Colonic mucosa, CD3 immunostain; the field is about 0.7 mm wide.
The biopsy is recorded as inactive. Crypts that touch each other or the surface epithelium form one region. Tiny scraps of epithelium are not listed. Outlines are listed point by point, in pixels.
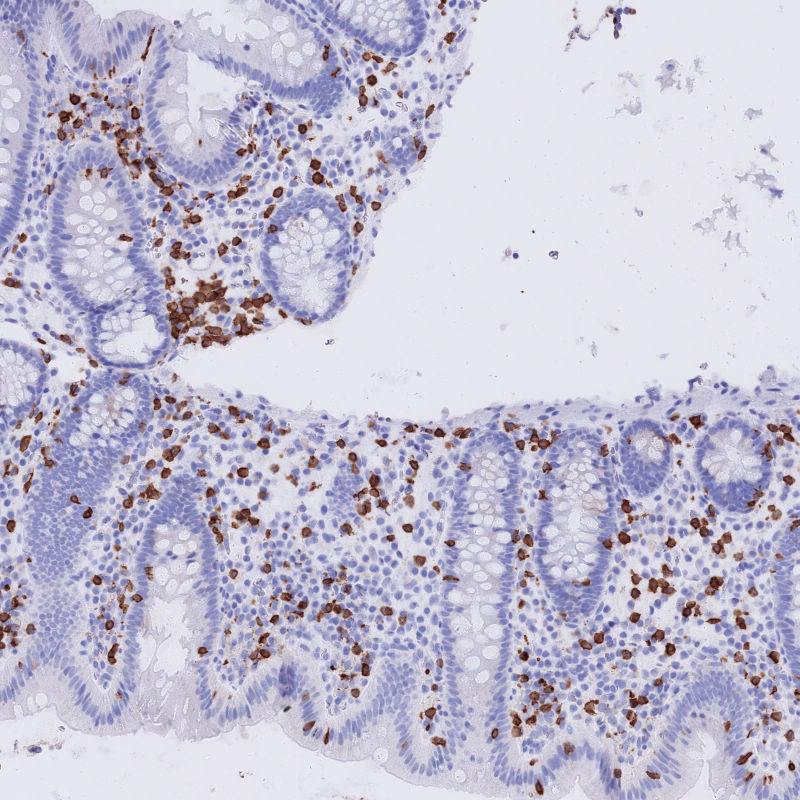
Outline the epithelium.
0,258 23,220 42,124 49,45 75,73 93,81 117,78 141,62 143,121 155,155 181,180 213,189 243,164 248,118 258,100 243,94 232,109 202,106 195,128 188,118 188,94 177,91 188,85 187,53 226,76 244,77 263,93 331,119 346,98 346,74 331,41 285,0 255,0 254,11 246,8 247,0 230,0 248,13 248,22 255,19 269,30 264,38 246,33 243,41 236,37 231,42 223,25 218,35 210,27 201,29 198,21 204,15 191,10 183,22 140,9 103,19 87,0 0,0 0,148 8,153 8,160 0,162
306,0 347,38 384,57 413,55 428,36 422,0
392,126 385,134 378,156 388,167 409,170 426,156 426,144 404,126
74,151 53,187 46,268 60,297 82,318 85,346 101,370 53,425 29,496 24,543 39,593 29,640 0,671 0,720 15,720 15,705 23,716 53,706 74,731 125,735 141,728 164,737 172,729 180,741 196,742 281,716 281,728 296,732 300,746 331,759 377,763 374,753 382,747 388,757 379,765 411,784 515,799 566,794 575,780 591,799 679,799 701,773 703,761 689,752 701,749 702,732 716,745 709,785 715,793 723,789 719,799 799,799 799,740 796,759 777,778 759,773 749,746 752,705 724,666 694,673 673,702 657,745 629,776 608,748 587,740 566,740 543,759 522,758 510,675 525,467 518,443 500,429 469,441 454,472 437,613 443,727 427,744 417,722 420,674 397,654 380,666 364,701 337,719 326,716 309,668 292,658 235,693 219,684 213,662 224,621 217,539 201,508 211,477 201,461 172,478 145,527 118,676 103,693 77,649 86,618 77,572 106,493 155,417 153,388 138,374 169,354 174,330 166,282 151,256 150,225 126,163 106,144; excluding 155,598 167,603 181,598 186,607 182,620 184,622 186,619 188,620 186,627 191,636 189,638 183,636 179,640 182,648 187,649 187,656 184,660 185,666 182,671 177,671 170,676 163,669 157,671 153,669 157,661 156,656 152,658 144,670 140,667 139,656 142,648 138,636 140,635 144,639 150,636 156,643 163,639 163,634 155,626 152,626 150,611 155,604; excluding 163,339 159,345 153,347 146,346 143,349 143,352 148,356 145,362 132,356 123,355 117,351 110,353 103,350 103,346 105,344 114,342 121,334 125,332 132,332 134,330 134,322 146,316 151,316 153,318 154,326 158,335
306,188 270,220 258,265 276,306 300,325 313,327 347,307 356,264 346,204; excluding 312,274 314,274 317,277 317,281 319,283 322,281 328,282 325,286 320,288 327,294 327,296 323,301 326,304 321,307 322,310 320,312 316,310 316,307 318,305 316,303 311,303 302,297 302,288 298,284 300,280 303,280 305,277 308,277
0,338 0,454 6,449 9,436 21,429 40,407 51,380 49,367 51,360 47,352 15,339
342,462 333,480 330,504 337,523 350,523 355,505 366,488 366,480 357,465
572,426 546,449 533,561 557,613 577,629 602,601 619,524 609,447 593,429
639,419 622,433 619,452 624,482 636,496 646,497 655,493 671,472 673,441 655,421
723,418 697,443 693,463 714,502 729,513 750,511 773,477 773,452 762,433 747,421
787,525 778,537 770,573 775,624 791,676 793,700 799,707 799,518
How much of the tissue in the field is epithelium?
About 50%.